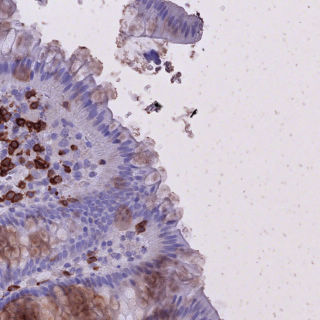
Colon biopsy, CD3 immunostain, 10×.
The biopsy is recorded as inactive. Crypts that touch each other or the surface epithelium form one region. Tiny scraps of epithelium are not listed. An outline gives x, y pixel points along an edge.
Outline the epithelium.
0,0 0,86 25,83 53,98 95,143 104,163 92,188 0,214 0,292 125,229 139,230 149,244 142,262 19,291 0,301 0,319 224,319 205,293 204,257 187,239 159,157 109,106 116,94 110,83 97,80 102,65 85,48 69,54 60,43 44,42 17,22 14,0
120,11 118,32 134,41 194,44 205,29 203,19 169,0 129,0
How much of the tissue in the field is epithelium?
About 65%.